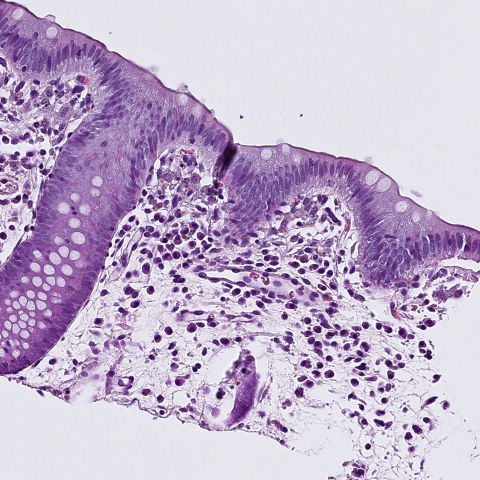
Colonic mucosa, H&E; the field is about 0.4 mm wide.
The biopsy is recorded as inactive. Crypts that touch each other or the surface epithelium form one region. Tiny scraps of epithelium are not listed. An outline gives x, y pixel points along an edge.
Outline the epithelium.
0,0 0,52 17,71 42,79 83,74 100,99 62,148 32,233 0,272 0,376 38,363 66,333 147,172 168,148 195,148 227,189 227,223 243,242 292,198 326,189 352,213 360,270 380,289 401,287 444,260 479,262 479,231 429,217 374,165 286,143 239,144 190,93 166,87 96,39
256,374 252,374 238,386 234,405 225,422 228,428 244,417 253,407 259,384
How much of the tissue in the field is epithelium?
About 40%.